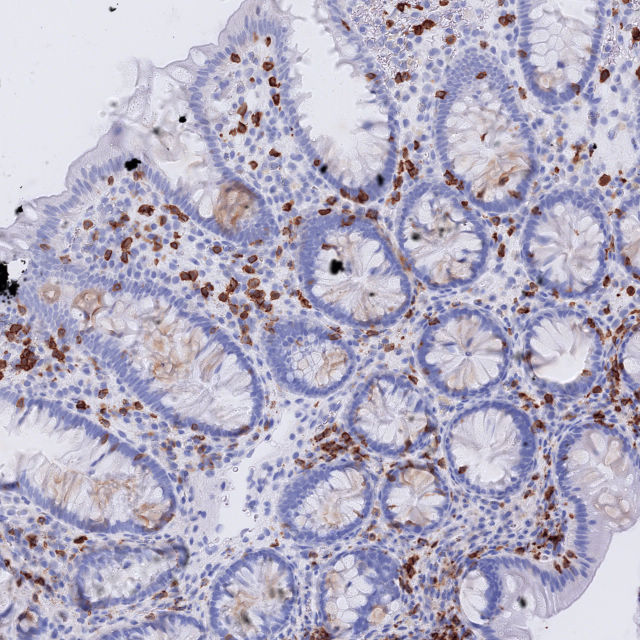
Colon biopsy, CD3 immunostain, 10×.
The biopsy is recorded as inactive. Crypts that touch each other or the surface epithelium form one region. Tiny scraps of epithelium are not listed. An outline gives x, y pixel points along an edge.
Epithelium makes up about 60% of the tissue, in 20 regions, 10 cut by the border.
Epithelium:
(347, 0) (314, 0) (311, 16) (333, 39) (335, 67) (351, 66) (350, 77) (362, 78) (374, 96) (358, 104) (376, 105) (386, 116) (366, 118) (355, 129) (368, 135) (370, 149) (358, 156) (358, 173) (332, 154) (332, 138) (313, 139) (312, 127) (300, 124) (307, 114) (298, 107) (310, 94) (294, 93) (302, 77) (294, 64) (304, 62) (297, 45) (290, 46) (298, 17) (282, 8) (283, 0) (244, 0) (216, 43) (193, 46) (162, 67) (135, 59) (133, 93) (112, 113) (109, 130) (67, 168) (65, 189) (22, 201) (14, 221) (0, 226) (0, 303) (12, 302) (50, 345) (73, 348) (175, 430) (213, 440) (252, 433) (266, 408) (252, 359) (171, 288) (85, 265) (64, 249) (65, 233) (105, 188) (129, 175) (228, 243) (261, 248) (278, 237) (265, 196) (229, 164) (222, 117) (210, 105) (219, 99) (212, 87) (258, 45) (273, 59) (279, 116) (312, 169) (344, 199) (382, 198) (400, 166) (400, 110) (381, 62) (350, 20); excluding (217, 393) (222, 389) (228, 390) (234, 396) (247, 393) (252, 410) (249, 414) (242, 413) (231, 417) (229, 415) (232, 411) (230, 407) (214, 404); excluding (195, 133) (197, 135) (196, 139) (198, 141) (202, 141) (206, 144) (205, 148) (199, 153) (202, 160) (190, 164) (185, 170) (187, 178) (185, 180) (180, 179) (176, 185) (173, 185) (171, 182) (171, 179) (156, 163) (156, 160) (157, 159) (161, 161) (176, 161) (180, 159) (187, 160) (189, 158) (189, 151) (187, 145) (180, 141) (180, 137) (181, 136) (188, 137) (191, 133); excluding (156, 73) (170, 77) (179, 86) (177, 90) (172, 88) (170, 90) (170, 97) (162, 101) (160, 107) (164, 110) (164, 113) (158, 125) (155, 124) (156, 118) (148, 115) (150, 108) (149, 101) (152, 94) (152, 81)
(486, 52) (466, 48) (447, 70) (433, 131) (455, 186) (430, 179) (406, 196) (396, 219) (398, 249) (362, 214) (306, 216) (298, 251) (303, 287) (313, 306) (339, 323) (396, 324) (413, 300) (411, 274) (435, 291) (469, 290) (486, 272) (491, 249) (471, 206) (508, 213) (530, 194) (540, 165) (531, 116) (516, 83)
(517, 0) (517, 57) (524, 83) (546, 107) (566, 105) (581, 95) (597, 69) (611, 0) (589, 0) (594, 6) (584, 11) (594, 18) (591, 24) (563, 15) (558, 7) (548, 9) (546, 0)
(568, 187) (547, 195) (532, 209) (521, 236) (520, 254) (539, 286) (565, 299) (580, 299) (602, 286) (611, 249) (610, 228) (592, 194)
(639, 192) (622, 201) (615, 211) (612, 228) (618, 261) (639, 281)
(270, 325) (262, 344) (281, 387) (299, 396) (324, 398) (350, 379) (356, 354) (342, 337) (306, 318)
(376, 373) (361, 385) (348, 405) (346, 419) (350, 431) (367, 448) (386, 458) (399, 458) (430, 446) (436, 431) (431, 402) (404, 377) (393, 372)
(470, 306) (428, 319) (416, 349) (429, 384) (455, 399) (489, 392) (505, 381) (511, 367) (512, 345) (500, 323)
(542, 311) (525, 327) (521, 352) (524, 370) (545, 391) (563, 397) (583, 396) (602, 380) (606, 343) (603, 331) (586, 312) (562, 305); excluding (540, 329) (544, 332) (549, 328) (557, 331) (560, 327) (565, 327) (573, 338) (571, 347) (573, 352) (579, 347) (588, 347) (585, 366) (575, 379) (560, 383) (539, 375) (545, 367) (557, 362) (555, 356) (545, 357) (533, 346) (533, 339) (541, 342)
(639, 321) (624, 335) (616, 359) (626, 389) (639, 404)
(0, 384) (0, 414) (13, 409) (7, 426) (10, 432) (30, 425) (28, 417) (34, 407) (33, 424) (42, 423) (50, 436) (61, 438) (75, 432) (71, 448) (53, 461) (41, 451) (19, 452) (14, 478) (8, 480) (0, 473) (1, 493) (25, 498) (88, 535) (153, 537) (175, 519) (179, 498) (158, 460) (55, 400) (28, 396)
(368, 470) (358, 462) (345, 462) (297, 478) (279, 499) (278, 516) (285, 534) (309, 545) (346, 539) (370, 514) (374, 487)
(398, 465) (385, 474) (380, 492) (385, 519) (399, 531) (430, 534) (440, 527) (451, 507) (448, 485) (428, 462)
(486, 401) (451, 420) (444, 451) (460, 483) (503, 500) (528, 480) (537, 457) (537, 434) (529, 416) (515, 405); excluding (478, 414) (482, 415) (485, 425) (493, 432) (505, 421) (509, 422) (509, 429) (504, 441) (499, 447) (494, 445) (491, 447) (491, 454) (488, 458) (490, 463) (497, 458) (502, 458) (506, 462) (502, 469) (503, 475) (498, 480) (487, 483) (482, 482) (480, 476) (476, 476) (472, 480) (470, 465) (468, 463) (458, 465) (456, 463) (457, 456) (453, 453) (453, 450) (460, 446) (476, 452) (481, 451) (482, 446) (475, 439) (464, 435) (466, 427) (475, 421)
(619, 427) (587, 421) (558, 445) (554, 473) (572, 520) (571, 543) (559, 561) (504, 554) (470, 558) (454, 585) (460, 624) (480, 639) (533, 639) (528, 616) (545, 621) (569, 608) (589, 587) (613, 536) (637, 523) (639, 446)
(0, 548) (0, 576) (2, 572) (9, 574) (0, 582) (0, 630) (16, 620) (19, 639) (36, 639) (44, 632) (47, 624) (44, 611) (38, 603) (27, 606) (23, 612) (19, 610) (27, 596) (26, 583) (22, 574)
(189, 552) (178, 542) (159, 547) (109, 544) (93, 548) (75, 563) (71, 583) (74, 601) (82, 610) (94, 611) (144, 600) (166, 588) (189, 564)
(207, 628) (192, 616) (163, 612) (130, 626) (108, 630) (96, 639) (208, 639)
(283, 556) (270, 549) (249, 551) (214, 581) (208, 614) (218, 638) (269, 639) (287, 626) (299, 588) (295, 570)
(385, 552) (347, 550) (323, 568) (317, 584) (317, 609) (322, 626) (332, 636) (359, 637) (400, 598) (400, 567)